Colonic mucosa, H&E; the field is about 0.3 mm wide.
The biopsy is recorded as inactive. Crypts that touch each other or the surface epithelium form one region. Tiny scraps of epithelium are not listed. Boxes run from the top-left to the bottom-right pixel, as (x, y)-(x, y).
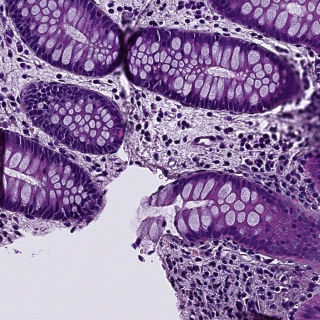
Epithelium:
(3, 0)-(301, 115)
(20, 81)-(127, 156)
(208, 0)-(319, 54)
(0, 128)-(106, 224)
(154, 170)-(319, 273)
(292, 293)-(319, 319)
Epithelium makes up about 55% of the tissue, in 6 regions, 5 cut by the border.